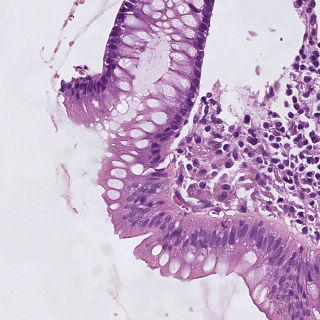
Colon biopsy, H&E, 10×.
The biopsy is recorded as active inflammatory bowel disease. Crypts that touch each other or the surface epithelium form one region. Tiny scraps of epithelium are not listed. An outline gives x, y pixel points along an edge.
Epithelium:
125,0 102,71 60,89 73,121 107,133 99,183 116,231 141,236 136,255 164,275 224,267 269,319 319,319 319,245 259,213 187,216 172,199 167,159 199,95 215,0; excluding 165,37 169,46 167,70 170,77 161,77 156,81 156,89 153,92 139,96 135,89 134,70 139,66 141,56 148,49 150,41
Epithelium makes up about 55% of the tissue, in 1 region, 1 cut by the border.